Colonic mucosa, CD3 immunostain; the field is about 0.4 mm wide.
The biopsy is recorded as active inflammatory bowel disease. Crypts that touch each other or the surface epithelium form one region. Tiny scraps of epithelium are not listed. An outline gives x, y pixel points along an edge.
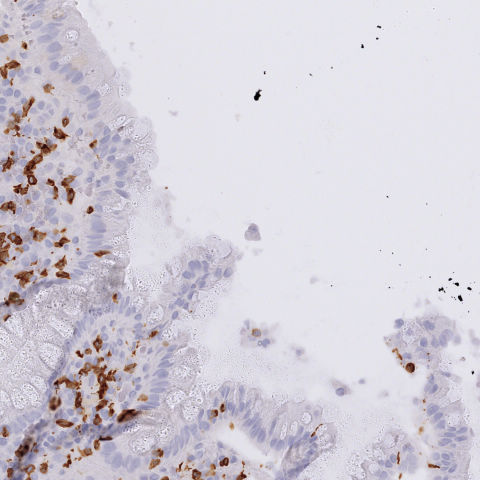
Epithelium:
(11, 0) (49, 74) (76, 104) (88, 146) (108, 173) (96, 185) (83, 243) (68, 267) (0, 300) (0, 439) (41, 420) (78, 348) (100, 328) (116, 325) (148, 349) (151, 364) (137, 404) (121, 412) (97, 446) (115, 475) (156, 470) (227, 426) (281, 459) (273, 479) (323, 479) (320, 463) (337, 451) (341, 435) (322, 407) (268, 397) (242, 381) (215, 383) (198, 375) (208, 350) (187, 323) (206, 319) (217, 307) (214, 296) (233, 279) (241, 258) (233, 245) (211, 235) (186, 246) (157, 274) (126, 270) (129, 233) (140, 208) (159, 210) (170, 224) (167, 195) (151, 197) (155, 133) (122, 99) (127, 84) (108, 64) (77, 3)
(398, 323) (391, 339) (398, 358) (405, 365) (423, 364) (428, 370) (420, 399) (424, 423) (431, 429) (424, 436) (430, 450) (428, 479) (472, 479) (470, 451) (475, 432) (461, 398) (452, 395) (461, 380) (441, 357) (450, 342) (459, 341) (455, 325) (438, 315) (417, 318) (407, 325)
(415, 447) (403, 431) (388, 427) (376, 441) (352, 454) (348, 469) (337, 479) (395, 479) (416, 469)
Epithelium makes up about 60% of the tissue, in 3 regions, 3 cut by the border.